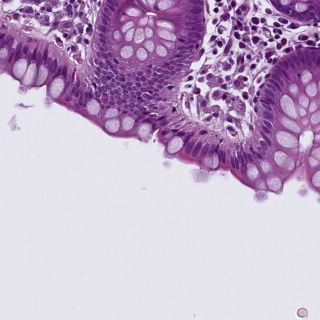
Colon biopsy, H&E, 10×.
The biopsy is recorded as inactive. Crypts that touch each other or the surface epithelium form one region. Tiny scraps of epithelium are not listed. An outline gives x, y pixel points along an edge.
Epithelium makes up about 65% of the tissue, in 2 regions, 2 cut by the border.
Epithelium:
0,13 0,72 23,91 43,88 51,102 111,127 114,138 156,140 167,157 230,173 257,192 278,194 299,179 319,195 319,49 299,49 272,69 254,123 232,139 195,122 179,102 206,33 204,0 105,0 79,65
269,0 278,11 289,18 303,23 319,23 319,0